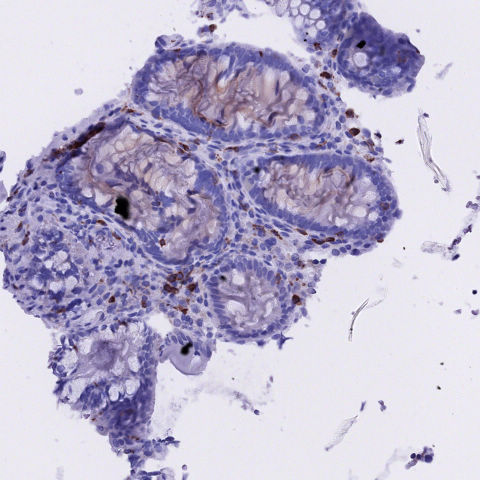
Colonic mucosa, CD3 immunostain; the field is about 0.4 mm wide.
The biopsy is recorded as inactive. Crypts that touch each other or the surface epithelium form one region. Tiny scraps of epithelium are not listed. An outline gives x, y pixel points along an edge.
Epithelium:
57,165 56,180 71,200 113,218 166,265 217,250 229,235 230,210 216,173 159,131 126,118 97,124
133,81 133,99 148,114 222,143 300,140 325,121 309,78 287,58 250,45 159,53
259,0 286,17 298,38 315,50 335,40 350,11 348,0
357,17 337,52 339,71 371,94 389,96 400,92 421,69 422,59 407,38 382,28 372,17
46,227 35,238 24,270 24,284 30,294 38,299 66,301 76,298 91,283 88,263 81,251 58,229
242,168 245,187 258,206 311,232 376,241 387,234 399,216 398,199 389,180 357,157 331,153 262,156
215,339 199,341 181,332 163,336 134,316 118,316 103,329 79,329 52,342 52,394 59,406 67,405 106,436 115,451 144,435 155,403 158,366 167,361 184,376 201,376 217,351
224,263 207,283 222,331 235,341 254,341 286,327 293,303 284,278 256,259
Epithelium makes up about 55% of the tissue, in 8 regions, 1 cut by the border.